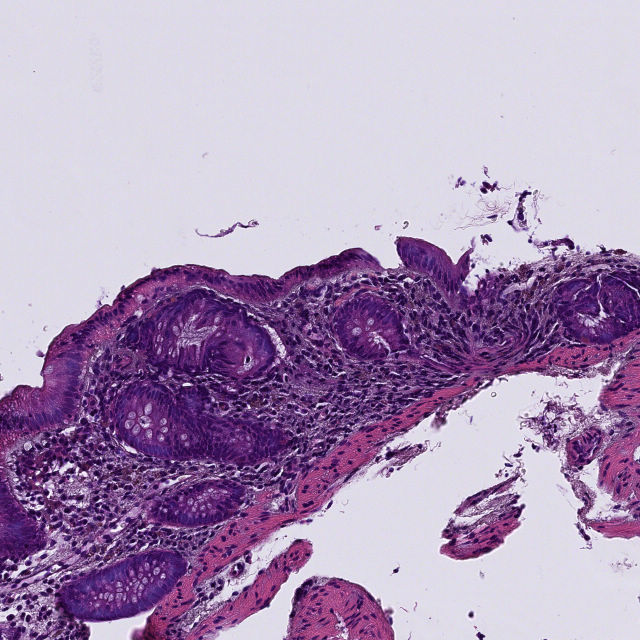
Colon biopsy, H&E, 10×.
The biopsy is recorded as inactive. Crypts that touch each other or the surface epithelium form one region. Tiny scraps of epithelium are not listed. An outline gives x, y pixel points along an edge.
Epithelium makes up about 30% of the tissue, in 7 regions, 2 cut by the border.
Epithelium:
379,262 353,248 278,277 176,265 152,272 88,319 68,326 49,346 42,384 18,386 0,400 0,558 23,559 47,542 11,492 8,454 31,437 75,420 85,368 101,350 134,347 155,368 210,377 223,388 239,389 271,369 277,348 267,330 213,290 262,305 299,287 373,269
397,240 396,252 407,268 427,276 448,301 461,306 471,302 472,295 466,286 470,273 469,252 454,261 445,251 425,240 412,237
111,410 119,437 141,453 160,460 247,467 271,460 289,448 286,435 276,427 203,413 140,381 130,383
338,310 334,332 354,358 379,362 409,348 401,316 382,298 360,295
639,274 620,270 600,281 564,282 551,297 551,312 576,341 607,346 627,339 639,329
245,489 228,479 195,481 152,495 143,508 149,519 163,525 192,529 212,526 237,511
186,561 176,551 149,549 78,576 62,588 57,605 69,619 85,622 138,616 176,589 186,574